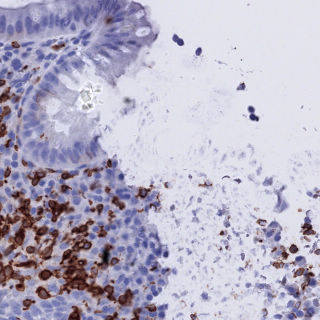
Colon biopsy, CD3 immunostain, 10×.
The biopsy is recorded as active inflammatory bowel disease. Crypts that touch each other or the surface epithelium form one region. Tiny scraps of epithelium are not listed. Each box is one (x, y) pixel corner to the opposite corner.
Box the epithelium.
(0, 0) to (157, 169)
(0, 297) to (77, 319)
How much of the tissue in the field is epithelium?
About 25%.